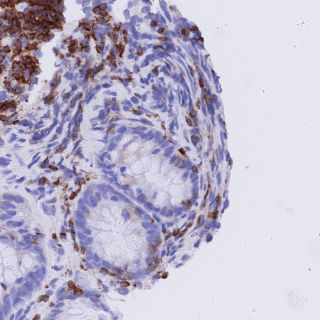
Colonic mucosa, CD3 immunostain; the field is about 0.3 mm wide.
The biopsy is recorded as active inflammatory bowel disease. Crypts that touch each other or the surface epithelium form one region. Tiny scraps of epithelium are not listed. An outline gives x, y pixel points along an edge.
Epithelium makes up about 30% of the tissue, in 3 regions, 2 cut by the border.
Epithelium:
122,124 105,134 94,154 98,178 79,197 71,221 90,268 138,283 161,264 163,234 154,217 175,220 189,213 201,198 202,176 159,129
10,190 0,196 0,319 11,319 12,312 41,288 48,272 43,234 33,224 29,199
43,319 120,319 120,316 99,291 72,281 59,289